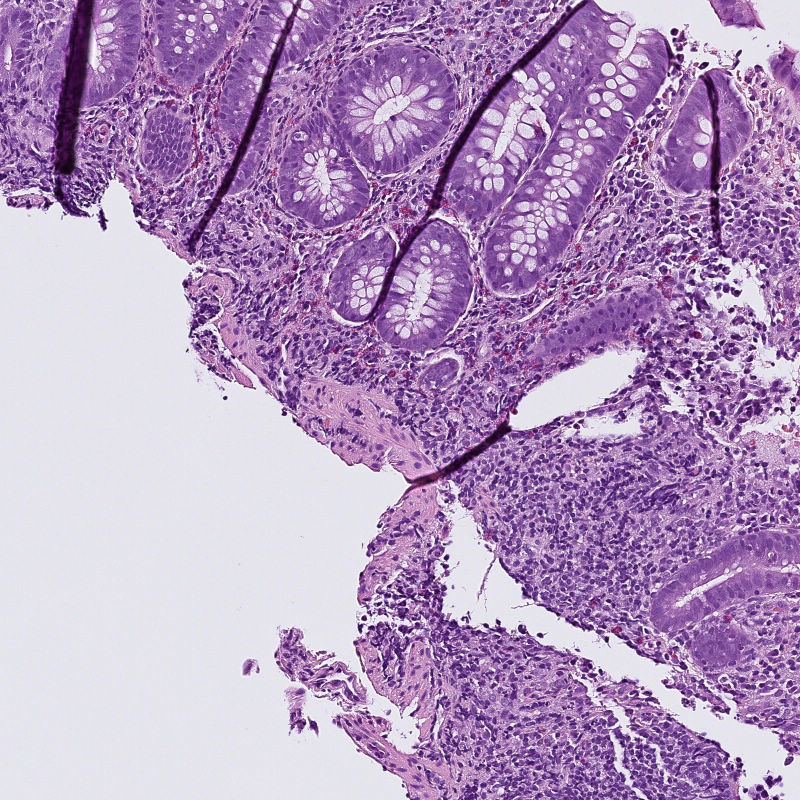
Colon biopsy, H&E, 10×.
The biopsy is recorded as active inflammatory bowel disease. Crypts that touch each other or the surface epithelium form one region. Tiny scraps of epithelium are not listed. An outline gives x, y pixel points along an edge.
Epithelium:
(23, 8) (11, 8) (0, 19) (0, 92) (10, 91) (22, 82) (33, 56) (37, 26) (31, 14)
(142, 0) (78, 0) (45, 64) (44, 98) (83, 109) (117, 95) (138, 61)
(161, 108) (147, 117) (142, 134) (142, 161) (150, 171) (171, 180) (186, 170) (195, 144) (189, 123) (171, 109)
(164, 76) (181, 87) (199, 79) (235, 36) (253, 0) (156, 0) (156, 56)
(395, 0) (264, 0) (218, 99) (219, 125) (237, 143) (217, 192) (220, 197) (242, 190) (263, 163) (274, 127) (269, 111) (274, 75) (304, 59) (350, 10)
(427, 51) (391, 45) (351, 64) (327, 111) (291, 135) (278, 179) (287, 210) (323, 230) (356, 219) (370, 200) (362, 169) (403, 171) (443, 139) (459, 100) (448, 68); excluding (409, 98) (408, 105) (401, 111) (392, 114) (387, 120) (379, 124) (374, 123) (374, 117) (377, 110) (388, 100) (398, 96)
(592, 0) (488, 90) (440, 172) (439, 200) (469, 220) (510, 200) (484, 252) (488, 280) (509, 295) (533, 287) (562, 255) (668, 71) (663, 34) (640, 32) (622, 57) (629, 32) (615, 30) (621, 19); excluding (521, 103) (524, 106) (521, 110) (521, 114) (518, 117) (513, 130) (513, 136) (507, 145) (505, 151) (499, 158) (496, 159) (494, 157) (495, 148) (498, 139) (502, 133) (506, 118) (510, 113) (511, 105) (513, 103)
(724, 68) (699, 78) (669, 135) (661, 175) (678, 192) (711, 188) (749, 141) (751, 117)
(708, 0) (720, 21) (727, 27) (750, 29) (759, 24) (756, 13) (747, 0)
(784, 49) (772, 57) (769, 66) (776, 80) (789, 92) (799, 110) (799, 70) (796, 66) (796, 55) (789, 49)
(442, 225) (415, 226) (401, 241) (374, 232) (348, 247) (328, 289) (337, 313) (374, 325) (400, 349) (419, 353) (438, 345) (473, 291) (467, 242); excluding (429, 270) (432, 275) (430, 281) (430, 289) (427, 294) (427, 299) (423, 304) (428, 309) (428, 312) (426, 314) (421, 313) (419, 317) (415, 320) (410, 320) (408, 310) (413, 307) (417, 300) (417, 280) (422, 269)
(458, 361) (450, 357) (435, 362) (420, 374) (416, 380) (416, 384) (426, 391) (435, 391) (445, 388) (457, 375) (459, 369)
(660, 303) (655, 296) (643, 292) (609, 298) (564, 322) (538, 344) (535, 358) (539, 362) (619, 341) (634, 325) (654, 314)
(799, 534) (739, 536) (685, 566) (652, 599) (653, 624) (673, 632) (752, 594) (799, 591)
(746, 635) (725, 627) (714, 626) (705, 630) (693, 643) (695, 661) (705, 670) (717, 671) (734, 665) (742, 657) (748, 641)
Epithelium makes up about 30% of the tissue, in 15 regions, 8 cut by the border.